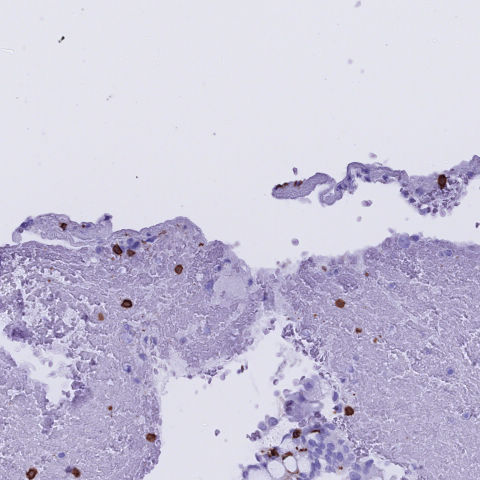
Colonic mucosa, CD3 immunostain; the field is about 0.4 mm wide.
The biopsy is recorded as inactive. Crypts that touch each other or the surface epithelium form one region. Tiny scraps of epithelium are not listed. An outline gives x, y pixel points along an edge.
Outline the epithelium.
(240, 474) (241, 479) (317, 479) (347, 470) (347, 479) (410, 479) (395, 473) (387, 477) (385, 468) (372, 459) (361, 462) (349, 459) (345, 440) (333, 430) (322, 412) (325, 395) (323, 379) (318, 373) (303, 382) (283, 404) (285, 417) (294, 425) (277, 438) (276, 445) (270, 436) (279, 427) (280, 419) (269, 415) (258, 424) (250, 439) (261, 447) (255, 461)
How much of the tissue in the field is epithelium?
About 5%.